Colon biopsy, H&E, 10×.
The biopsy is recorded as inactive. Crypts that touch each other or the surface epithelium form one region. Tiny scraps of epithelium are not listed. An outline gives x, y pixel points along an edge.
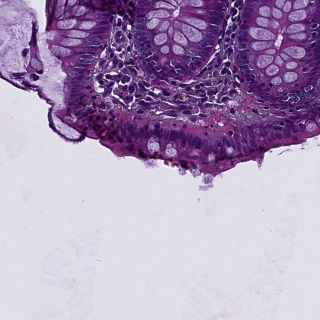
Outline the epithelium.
45,2 44,42 64,73 57,116 79,141 217,175 319,135 319,0 246,0 234,57 243,112 214,126 103,109 95,66 117,0
138,0 133,42 146,75 155,85 194,77 214,52 229,0
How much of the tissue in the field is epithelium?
About 65%.